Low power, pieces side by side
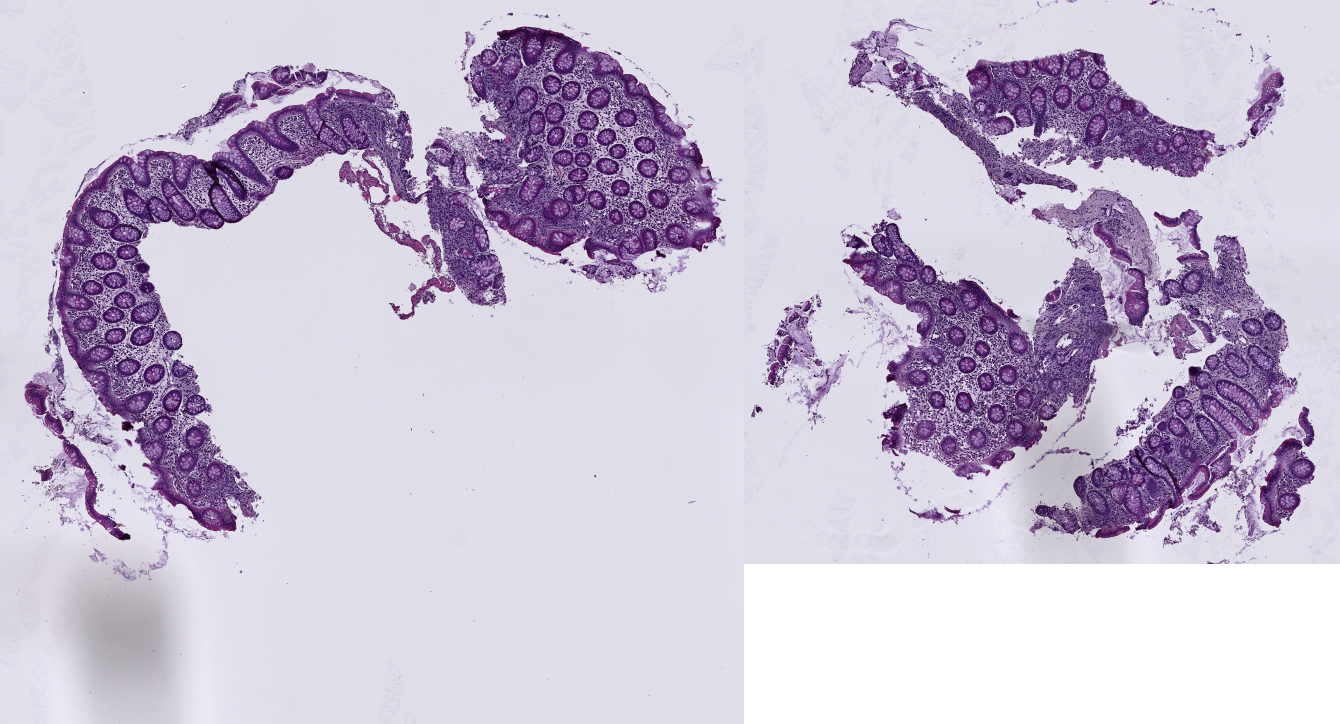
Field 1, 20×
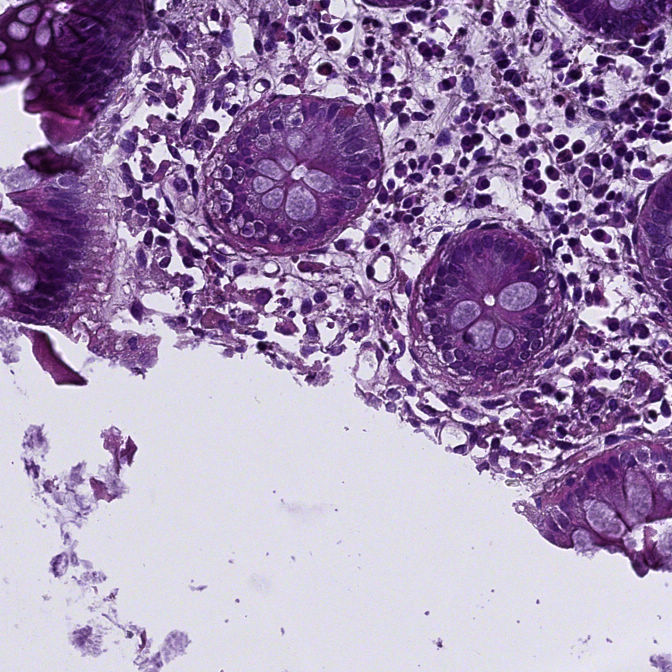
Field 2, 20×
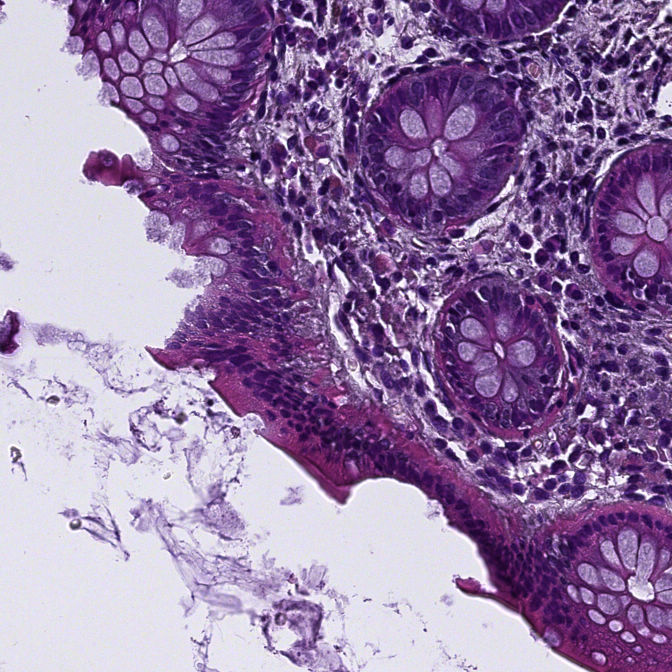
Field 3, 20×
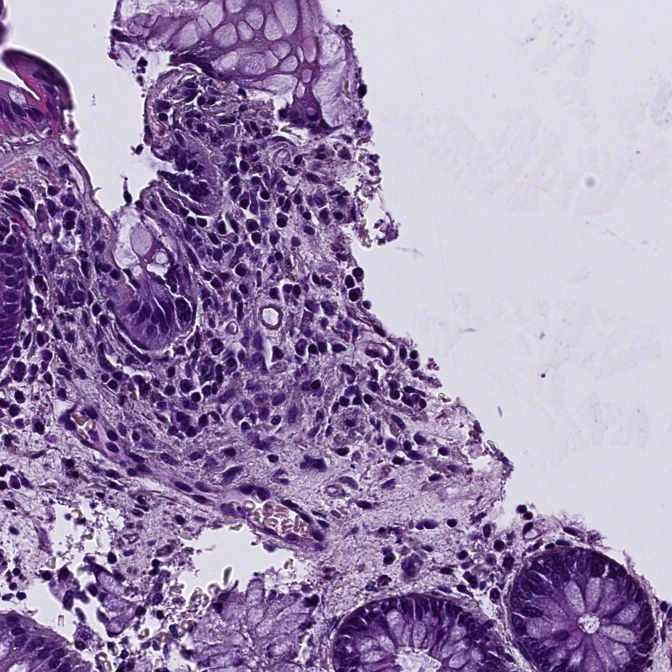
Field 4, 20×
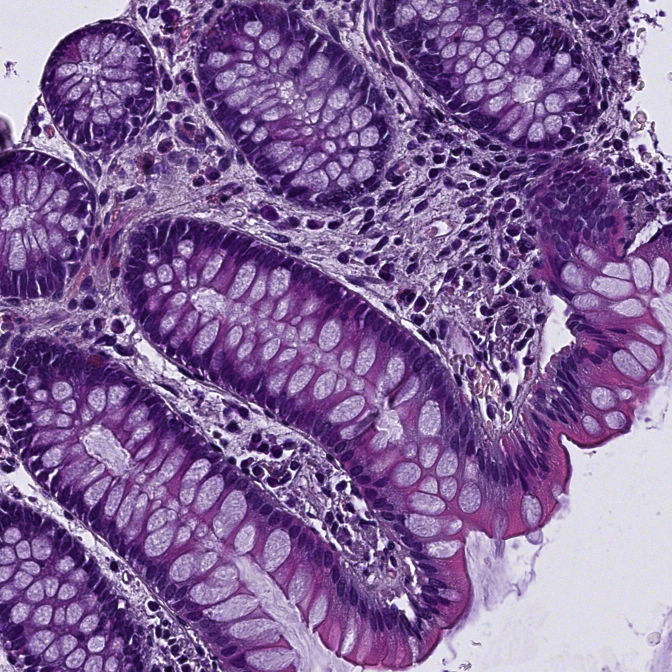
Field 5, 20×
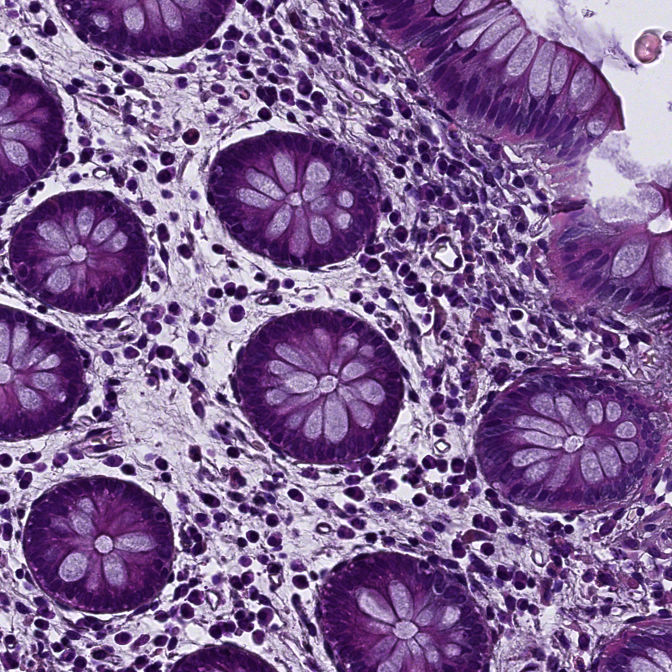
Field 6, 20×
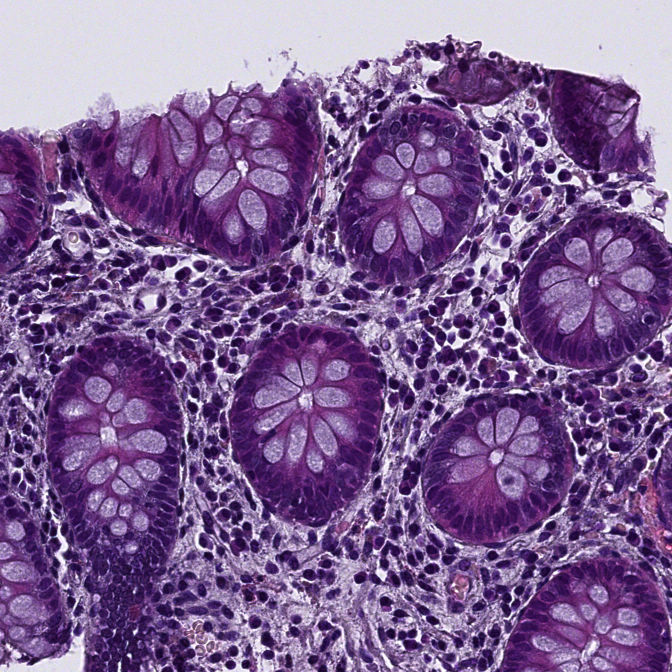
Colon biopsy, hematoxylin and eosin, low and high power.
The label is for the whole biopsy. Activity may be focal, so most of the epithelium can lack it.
No active colitis: no neutrophils within the epithelium.